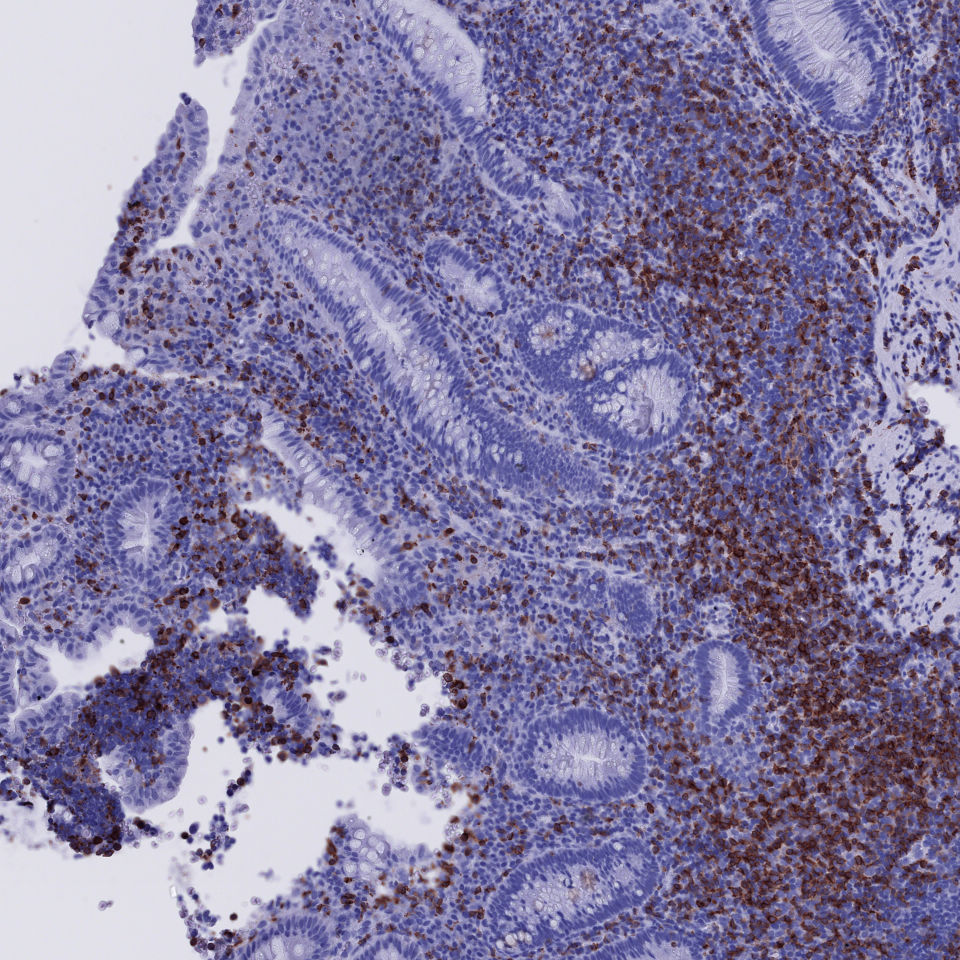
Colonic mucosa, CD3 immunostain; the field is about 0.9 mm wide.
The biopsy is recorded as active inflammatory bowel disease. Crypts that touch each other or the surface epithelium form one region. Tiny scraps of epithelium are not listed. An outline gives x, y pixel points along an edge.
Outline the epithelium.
(195, 100) (178, 109) (183, 119) (184, 134) (181, 140) (182, 153) (171, 189) (171, 207) (159, 230) (161, 237) (166, 240) (180, 229) (191, 202) (200, 191) (197, 181) (208, 162) (209, 117) (204, 107)
(224, 0) (197, 0) (195, 15) (192, 21) (191, 39) (193, 59) (198, 63) (205, 59) (203, 49) (203, 34) (212, 19) (218, 5)
(328, 0) (286, 0) (278, 18) (261, 30) (248, 51) (245, 75) (230, 113) (232, 116) (239, 115) (256, 103) (267, 67) (298, 40)
(363, 0) (415, 81) (448, 115) (499, 190) (534, 203) (566, 229) (591, 226) (610, 209) (595, 186) (567, 180) (503, 141) (487, 108) (483, 63) (474, 45) (439, 24) (433, 14) (401, 0)
(428, 0) (448, 14) (455, 16) (458, 29) (461, 30) (463, 28) (463, 0)
(748, 0) (758, 47) (821, 120) (837, 131) (868, 129) (884, 102) (888, 68) (877, 52) (880, 35) (858, 0)
(120, 215) (117, 218) (120, 228) (114, 241) (105, 248) (101, 264) (84, 297) (80, 322) (86, 330) (102, 336) (113, 347) (120, 349) (133, 366) (150, 378) (175, 379) (179, 374) (178, 369) (166, 351) (128, 331) (110, 300) (109, 289) (117, 268) (120, 247) (129, 226) (126, 218)
(254, 221) (257, 242) (341, 332) (360, 372) (455, 468) (522, 495) (610, 495) (605, 479) (569, 447) (495, 410) (474, 389) (427, 302) (370, 257) (295, 211) (270, 210)
(427, 248) (426, 265) (469, 313) (499, 317) (508, 309) (510, 293) (496, 272) (447, 240) (435, 241)
(75, 346) (44, 367) (36, 387) (9, 388) (0, 397) (0, 475) (25, 504) (44, 513) (59, 512) (67, 504) (76, 457) (60, 436) (12, 425) (52, 408) (69, 392) (82, 358)
(509, 325) (525, 367) (543, 389) (569, 400) (593, 438) (646, 451) (689, 421) (695, 376) (649, 332) (560, 303) (539, 304)
(150, 480) (128, 488) (115, 499) (105, 518) (113, 556) (140, 582) (154, 580) (174, 561) (192, 528) (184, 496) (177, 486)
(264, 406) (259, 416) (267, 439) (304, 480) (306, 503) (334, 516) (376, 562) (370, 604) (381, 610) (425, 604) (430, 598) (427, 579) (397, 532) (369, 509) (356, 485) (323, 458) (289, 418)
(54, 527) (27, 534) (0, 552) (0, 741) (3, 744) (20, 743) (32, 729) (37, 729) (47, 741) (58, 742) (86, 703) (76, 692) (59, 690) (59, 680) (44, 654) (46, 650) (53, 649) (72, 662) (80, 662) (102, 649) (119, 629) (153, 640) (161, 627) (161, 621) (134, 603) (119, 602) (86, 627) (73, 626) (48, 633) (38, 628) (18, 629) (13, 624) (13, 599) (57, 576) (74, 551) (73, 542)
(544, 593) (554, 603) (599, 607) (631, 635) (645, 635) (656, 626) (652, 588) (625, 575) (612, 575) (599, 566) (561, 565) (556, 574) (563, 583)
(714, 639) (700, 647) (695, 670) (701, 726) (706, 736) (719, 739) (753, 704) (755, 682) (753, 664) (742, 648)
(192, 726) (179, 725) (165, 735) (164, 761) (157, 778) (151, 783) (143, 781) (142, 774) (136, 767) (135, 752) (129, 744) (117, 748) (102, 758) (102, 769) (117, 789) (117, 797) (131, 810) (143, 812) (165, 804) (178, 793) (186, 775) (189, 751) (195, 738)
(266, 679) (259, 687) (259, 696) (273, 708) (278, 722) (299, 738) (306, 739) (320, 716) (316, 697) (304, 685) (281, 678)
(407, 783) (416, 795) (426, 797) (447, 778) (486, 773) (490, 759) (480, 741) (467, 730) (452, 724) (427, 724) (416, 736) (428, 758) (414, 766)
(509, 768) (514, 780) (546, 796) (607, 803) (646, 781) (647, 752) (617, 717) (580, 707) (534, 722)
(331, 831) (343, 878) (366, 889) (385, 886) (396, 868) (424, 864) (435, 852) (425, 841) (392, 843) (355, 815) (339, 819)
(655, 854) (644, 841) (621, 837) (599, 847) (550, 852) (521, 865) (488, 909) (491, 944) (502, 954) (534, 953) (637, 907) (658, 882)
(336, 932) (323, 914) (296, 909) (259, 931) (235, 959) (331, 959)
(427, 958) (415, 941) (399, 934) (385, 935) (372, 940) (353, 959)
(704, 958) (700, 945) (684, 932) (651, 927) (579, 959)
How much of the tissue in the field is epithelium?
About 25%.